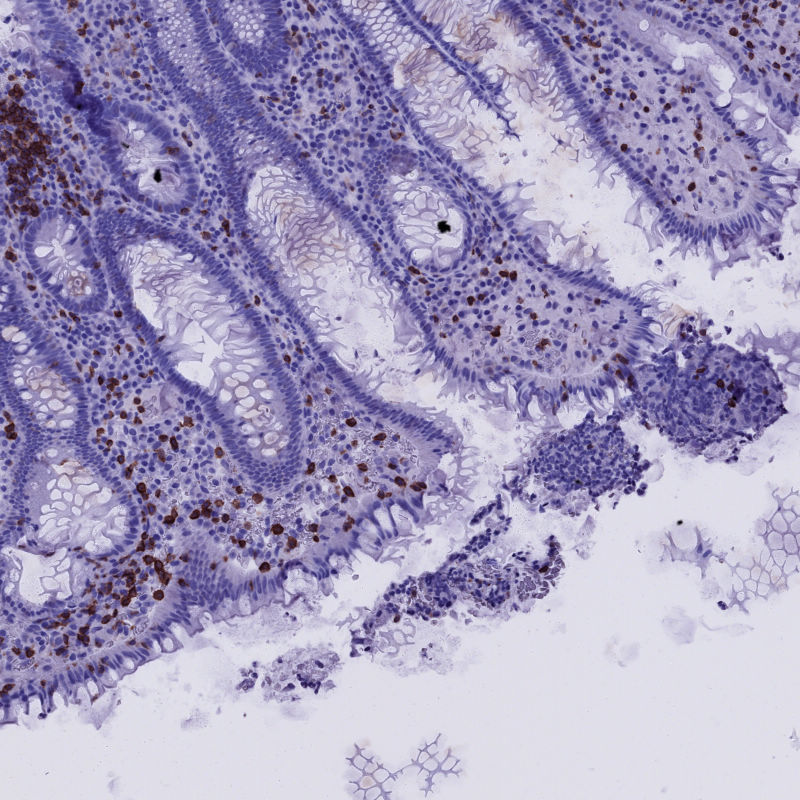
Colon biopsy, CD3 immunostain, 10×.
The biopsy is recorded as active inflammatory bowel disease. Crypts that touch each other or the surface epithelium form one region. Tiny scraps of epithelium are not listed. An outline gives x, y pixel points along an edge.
Epithelium makes up about 55% of the tissue, in 8 regions, 4 cut by the border.
Epithelium:
799,86 760,70 723,32 650,1 585,0 590,14 632,51 683,83 742,154 750,182 745,203 728,214 682,210 626,155 616,131 619,108 591,100 569,54 518,1 321,0 421,144 490,205 527,257 567,288 625,314 620,346 597,371 549,378 497,359 469,361 447,343 361,214 267,113 242,72 273,80 288,70 296,44 283,0 136,0 150,58 214,156 233,230 258,287 303,335 316,364 346,398 412,447 418,467 404,489 366,498 343,532 277,569 245,571 207,536 179,533 170,585 147,625 111,649 0,688 0,730 23,717 46,721 60,704 87,710 102,701 107,718 122,681 175,656 210,628 299,606 312,614 337,581 355,572 361,555 382,564 389,550 411,546 427,528 466,528 480,483 479,449 447,410 386,397 384,386 429,378 445,399 480,402 513,416 538,447 562,427 565,413 591,421 627,407 639,392 641,371 679,347 685,310 669,303 659,284 620,286 600,246 581,234 567,235 549,219 530,217 536,207 523,195 526,182 503,175 490,182 482,174 488,147 522,140 515,102 562,127 553,138 555,153 590,160 600,182 626,183 633,198 628,222 650,251 671,244 671,256 704,259 717,275 750,259 753,248 779,244 799,205 799,163 789,143 799,131; excluding 330,266 348,267 351,284 357,289 368,289 376,295 378,300 373,307 380,317 392,322 393,341 396,345 394,352 407,359 404,367 389,365 381,369 381,359 375,351 359,342 350,349 338,338 337,334 344,324 360,330 361,323 356,319 340,319 328,307 330,294 327,289 328,280 321,273
7,0 12,16 8,35 0,37 0,70 24,65 90,138 128,196 164,214 188,212 199,196 199,177 170,128 149,108 88,85 84,47 52,0
0,170 0,391 22,433 0,507 0,601 41,618 85,596 94,569 136,543 140,518 91,439 83,379 1,265 8,212
38,214 25,230 24,255 57,302 94,314 108,303 110,285 124,323 169,384 202,405 259,491 282,493 303,475 301,394 234,270 188,233 122,208 106,208 95,226 103,268 76,213 54,207; excluding 193,326 197,326 209,339 221,347 220,355 209,365 212,375 207,384 187,378 178,369 181,363 203,361 202,353 196,351 185,340 186,332
371,136 361,157 363,177 395,247 409,265 432,275 455,270 473,241 466,198 409,147
737,337 736,343 741,350 766,359 787,383 799,383 799,332 791,330 768,337 759,329 753,329
523,453 519,453 510,460 497,482 497,488 506,494 508,502 514,507 524,506 529,498 524,482 527,466
396,606 385,603 365,611 361,623 352,633 355,646 368,654 375,654 406,645 404,618